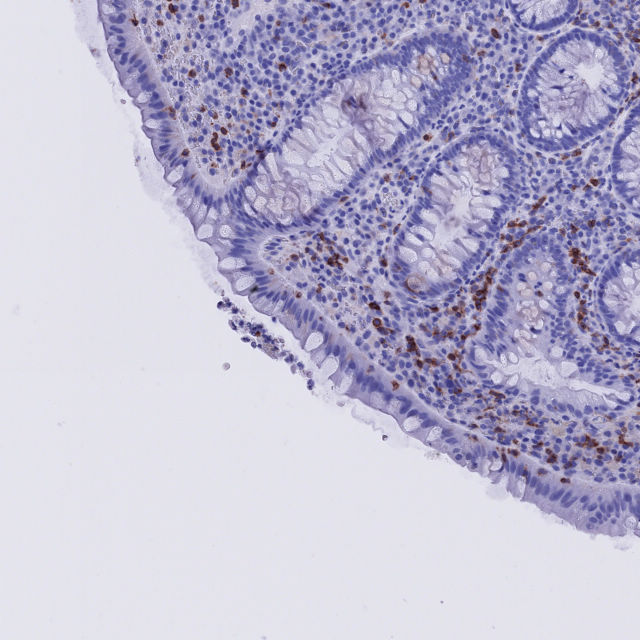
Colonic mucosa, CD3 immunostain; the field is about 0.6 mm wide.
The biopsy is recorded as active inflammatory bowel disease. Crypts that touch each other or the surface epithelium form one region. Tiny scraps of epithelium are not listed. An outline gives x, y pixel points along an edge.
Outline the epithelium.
(95, 0) (109, 58) (140, 114) (175, 203) (213, 250) (217, 270) (231, 289) (286, 329) (313, 371) (324, 370) (339, 395) (388, 416) (406, 435) (502, 484) (513, 498) (590, 535) (639, 538) (639, 490) (571, 481) (449, 424) (358, 353) (259, 254) (267, 237) (318, 222) (384, 162) (422, 137) (473, 76) (474, 60) (462, 33) (435, 30) (411, 36) (392, 51) (339, 72) (278, 139) (259, 151) (242, 177) (213, 185) (185, 143) (139, 35) (136, 0)
(506, 0) (518, 24) (530, 31) (540, 32) (561, 26) (574, 13) (580, 0)
(593, 31) (570, 31) (554, 41) (530, 68) (518, 106) (523, 136) (530, 144) (546, 152) (567, 150) (596, 135) (615, 119) (628, 89) (631, 66) (618, 46)
(639, 104) (624, 123) (624, 129) (614, 145) (611, 159) (611, 178) (615, 190) (630, 209) (639, 213)
(497, 135) (463, 137) (421, 181) (390, 265) (396, 287) (418, 300) (461, 289) (517, 203) (517, 155)
(536, 236) (504, 268) (467, 360) (486, 387) (553, 414) (620, 414) (635, 400) (631, 380) (583, 343) (569, 310) (566, 254)
(630, 248) (601, 275) (596, 302) (611, 335) (639, 347) (639, 248)
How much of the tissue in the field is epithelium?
About 50%.